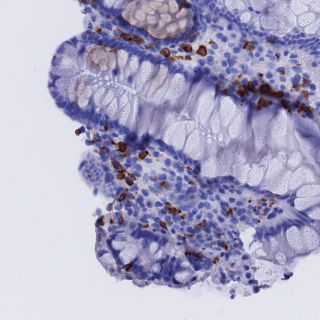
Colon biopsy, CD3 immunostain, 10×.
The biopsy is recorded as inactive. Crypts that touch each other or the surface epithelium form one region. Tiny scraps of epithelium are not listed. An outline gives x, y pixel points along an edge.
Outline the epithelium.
(59, 46) (48, 88) (66, 115) (179, 159) (206, 187) (283, 203) (290, 216) (251, 236) (255, 257) (287, 266) (319, 254) (319, 125) (301, 104) (270, 88) (227, 86) (207, 69) (85, 32)
(82, 0) (159, 44) (193, 43) (204, 30) (207, 10) (276, 49) (300, 54) (319, 83) (319, 0)
(109, 228) (108, 254) (119, 268) (138, 279) (183, 290) (215, 273) (212, 260) (175, 239) (123, 219)
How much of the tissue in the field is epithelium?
About 60%.